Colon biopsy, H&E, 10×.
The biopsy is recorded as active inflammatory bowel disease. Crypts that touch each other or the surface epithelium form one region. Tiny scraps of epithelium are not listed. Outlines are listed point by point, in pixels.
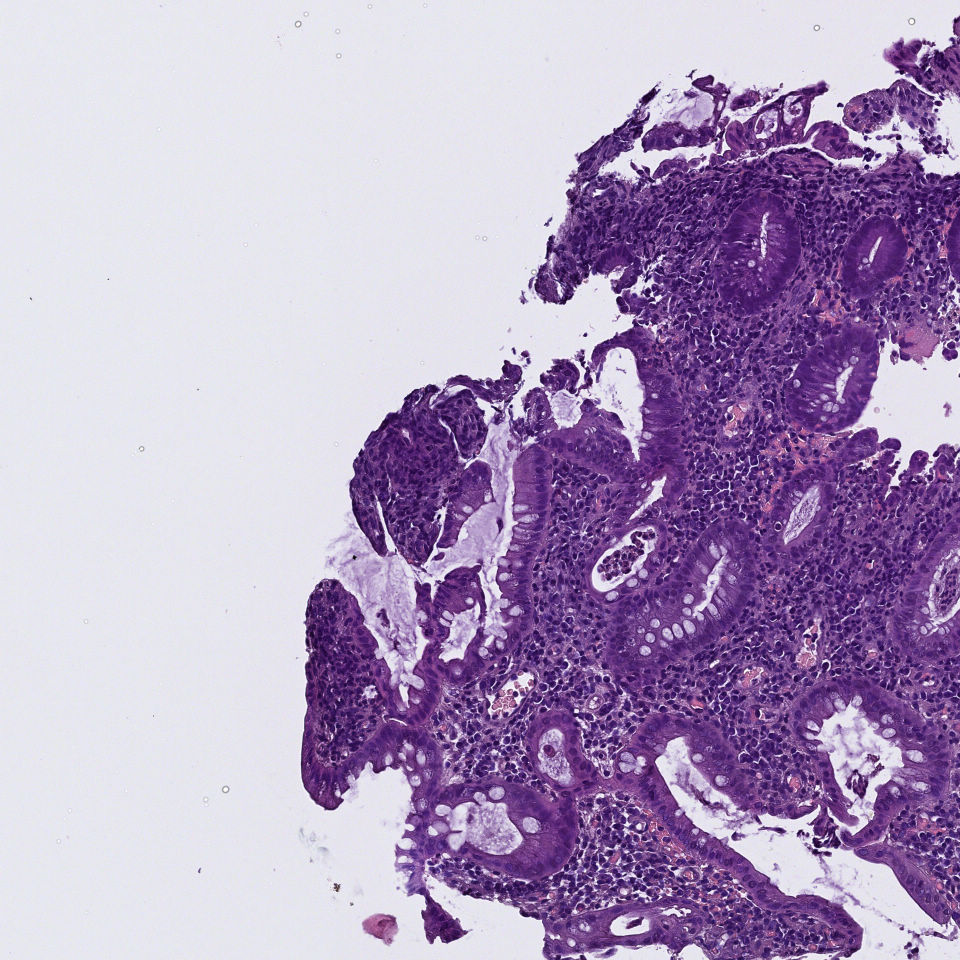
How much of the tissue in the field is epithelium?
About 35%.
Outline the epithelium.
641,139 645,151 703,148 714,143 716,151 709,160 712,167 736,161 746,152 755,157 769,149 786,145 810,144 836,160 863,156 862,148 850,139 845,128 827,120 808,124 813,100 827,91 824,83 792,91 764,106 748,120 732,122 723,116 727,106 734,112 751,108 761,101 761,94 748,90 729,105 731,90 725,84 716,82 710,74 692,82 695,88 712,97 713,110 709,117 691,127 679,121 656,125
941,102 906,80 898,79 888,88 874,89 854,97 843,109 843,120 852,129 868,133 887,123 896,112 911,128 922,126 932,133 935,116 930,109
884,52 884,57 893,65 914,62 916,54 921,47 921,42 914,40 910,44 904,45 903,41 900,40
621,245 603,253 594,271 607,277 621,275 611,283 618,309 633,317 633,326 599,344 588,360 577,356 585,369 585,383 579,388 576,366 555,360 539,376 541,385 522,399 522,425 533,443 519,451 513,465 513,525 495,576 501,598 508,601 500,609 505,636 488,635 483,625 488,606 480,565 456,567 438,583 435,594 430,584 417,582 413,611 426,643 412,671 419,682 402,686 393,681 356,598 340,581 330,579 326,590 342,608 394,719 358,752 333,765 317,755 311,724 316,686 310,664 304,664 304,787 317,804 333,810 364,771 402,772 412,806 405,822 412,828 401,836 410,844 395,847 395,867 406,879 408,894 424,899 421,915 430,942 439,938 449,943 464,931 430,895 424,880 428,859 468,858 488,870 524,879 553,873 575,845 576,799 594,792 602,780 583,753 578,722 564,712 539,718 525,740 534,770 556,792 551,800 508,778 447,783 439,747 423,728 444,685 472,681 506,656 531,628 532,567 547,528 551,455 592,466 619,488 609,534 593,551 585,582 606,607 605,657 616,673 646,680 716,640 738,618 756,585 752,535 737,521 711,527 672,573 654,585 666,563 667,526 658,513 671,508 687,481 681,450 684,409 673,379 654,365 652,342 643,328 660,305 653,297 632,292 643,269 639,259; excluding 437,808 445,806 454,810 462,804 476,804 480,798 496,805 504,804 521,841 517,847 497,854 486,852 469,841 459,843 448,816 438,814; excluding 550,730 559,730 563,734 564,755 569,764 571,776 568,783 562,783 539,769 541,739; excluding 478,605 480,610 478,621 480,625 468,644 464,655 461,658 453,658 446,661 442,658 444,652 443,644 450,636 455,617; excluding 654,527 657,542 642,567 610,590 596,589 592,585 591,573 603,553 637,527; excluding 618,348 628,350 634,357 643,387 644,401 640,410 642,428 636,437 639,443 638,459 632,452 630,441 621,433 623,424 617,415 585,399 580,407 581,417 571,427 559,428 547,398 548,394 553,395 563,388 578,395 581,388 588,388 593,382 592,372 595,373 597,383 607,355
700,162 697,158 690,160 676,157 673,159 666,159 659,164 653,174 653,177 655,179 660,179 673,173 684,174 691,168 697,167
775,193 750,197 726,229 716,277 724,303 741,315 772,304 802,256 800,232 786,202
889,217 873,217 867,220 845,249 841,279 844,287 855,297 881,289 905,264 908,253 903,231
959,210 956,213 955,218 952,222 952,225 946,237 946,251 949,265 954,276 959,280
521,369 519,366 505,360 501,369 503,376 499,379 493,380 490,377 472,379 465,375 459,375 450,379 449,383 469,387 474,393 491,403 493,399 496,399 499,402 503,400 507,404 520,388
866,328 847,326 802,361 785,385 786,406 794,422 811,432 829,434 860,418 871,398 881,357 875,336
488,465 475,462 461,472 448,497 445,518 436,544 438,549 445,550 457,544 466,523 493,500 493,475
928,453 916,450 908,468 898,476 900,483 890,485 900,463 893,461 900,441 889,437 879,442 875,427 856,431 842,451 824,463 803,468 774,494 764,520 765,549 778,565 793,565 819,546 835,507 836,468 851,466 880,453 876,495 880,502 888,505 907,493 913,476 925,468
959,517 920,558 892,615 893,638 921,661 959,651
647,722 614,757 608,786 633,795 678,847 730,873 761,905 823,920 850,954 861,947 862,929 841,904 786,894 726,838 703,830 687,815 656,762 671,741 684,742 693,766 741,812 796,820 820,808 811,823 816,836 829,846 842,842 862,859 888,867 929,917 942,925 950,921 937,886 897,848 878,841 900,810 938,799 950,776 945,735 908,706 852,676 805,694 792,708 791,726 825,793 809,805 762,801 711,727 673,714; excluding 849,706 878,726 875,732 900,750 903,764 885,784 876,789 874,815 854,834 841,829 836,823 838,820 851,827 856,825 859,819 849,813 853,804 844,795 830,757 821,748 822,742 819,739 824,721 845,711
704,922 703,909 693,901 668,896 619,904 558,923 536,911 519,909 523,917 542,923 546,959 587,959 587,953 616,946 665,945 679,950 690,944; excluding 610,925 617,916 635,916 649,921 650,929 640,934 615,935 611,932